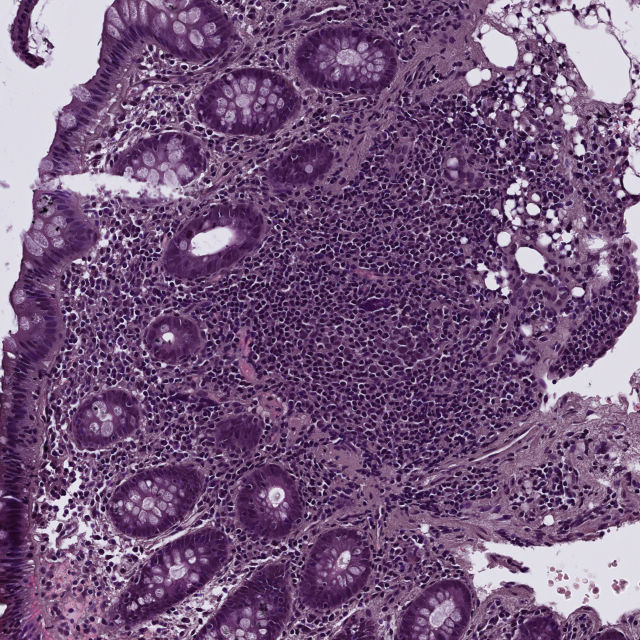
Colon biopsy, H&E, 10×.
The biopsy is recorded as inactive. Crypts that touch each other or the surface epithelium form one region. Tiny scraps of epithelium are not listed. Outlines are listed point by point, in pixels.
Epithelium makes up about 25% of the tissue, in 18 regions, 6 cut by the border.
Epithelium:
(210, 0) (115, 0) (104, 16) (98, 68) (59, 114) (39, 167) (32, 222) (22, 238) (19, 277) (9, 297) (17, 330) (2, 350) (0, 639) (55, 639) (43, 626) (36, 598) (32, 510) (44, 435) (36, 389) (63, 333) (56, 284) (62, 270) (100, 237) (63, 178) (86, 169) (88, 156) (98, 147) (102, 113) (145, 51) (157, 48) (199, 63) (228, 50) (233, 24)
(22, 0) (10, 28) (12, 49) (27, 65) (34, 68) (44, 61) (29, 50) (33, 11) (40, 0)
(195, 105) (198, 116) (215, 131) (259, 137) (291, 122) (301, 101) (282, 76) (267, 69) (241, 68) (209, 84)
(297, 47) (294, 54) (297, 74) (307, 84) (324, 91) (360, 96) (378, 94) (394, 80) (399, 67) (388, 41) (356, 25) (321, 28)
(207, 161) (196, 139) (185, 133) (167, 132) (140, 140) (120, 153) (110, 172) (157, 187) (183, 187) (202, 174)
(263, 217) (245, 203) (213, 206) (168, 243) (164, 268) (175, 278) (189, 281) (234, 265) (257, 247) (266, 228); excluding (231, 232) (232, 235) (228, 242) (220, 249) (206, 254) (194, 253) (196, 247) (193, 239) (197, 235) (216, 229) (227, 229)
(332, 146) (323, 141) (310, 141) (296, 146) (272, 161) (265, 176) (274, 188) (301, 188) (324, 179) (332, 169) (336, 158)
(164, 316) (150, 327) (146, 334) (146, 346) (157, 359) (175, 364) (192, 355) (201, 338) (190, 320) (179, 316)
(136, 399) (118, 389) (90, 397) (72, 418) (71, 435) (75, 442) (87, 449) (100, 449) (127, 438) (141, 423)
(192, 465) (170, 465) (141, 471) (115, 492) (107, 507) (112, 524) (119, 532) (138, 539) (167, 532) (191, 512) (200, 497) (203, 479)
(262, 420) (255, 414) (243, 414) (224, 420) (215, 432) (218, 447) (230, 453) (251, 451) (262, 435) (264, 427)
(268, 465) (243, 481) (237, 498) (237, 518) (251, 534) (275, 540) (297, 527) (305, 504) (293, 477) (277, 465)
(230, 540) (204, 527) (160, 548) (110, 609) (110, 628) (123, 631) (150, 621) (200, 591) (226, 565)
(290, 571) (281, 564) (260, 569) (192, 639) (277, 639) (291, 610)
(353, 528) (329, 530) (311, 549) (302, 572) (299, 595) (313, 610) (323, 611) (346, 603) (365, 588) (371, 577) (371, 546) (366, 536)
(378, 631) (372, 621) (359, 617) (347, 623) (333, 639) (378, 639)
(470, 588) (453, 579) (430, 586) (410, 604) (394, 639) (461, 639) (472, 615)
(558, 622) (550, 615) (532, 618) (524, 624) (515, 639) (562, 639)